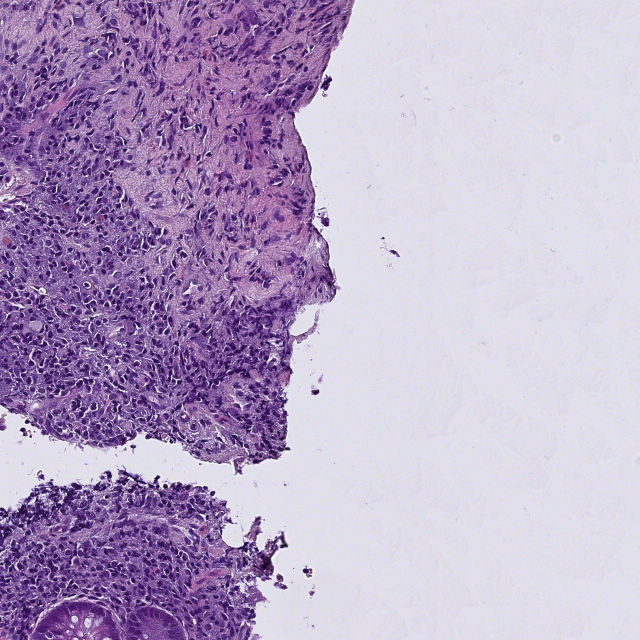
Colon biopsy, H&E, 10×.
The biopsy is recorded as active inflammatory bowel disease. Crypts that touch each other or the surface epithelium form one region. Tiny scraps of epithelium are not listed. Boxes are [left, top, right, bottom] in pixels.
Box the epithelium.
[33, 601, 121, 639]
[126, 607, 186, 639]
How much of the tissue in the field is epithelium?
Under 5%.